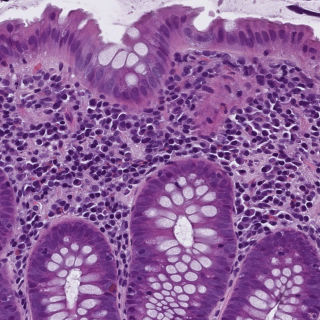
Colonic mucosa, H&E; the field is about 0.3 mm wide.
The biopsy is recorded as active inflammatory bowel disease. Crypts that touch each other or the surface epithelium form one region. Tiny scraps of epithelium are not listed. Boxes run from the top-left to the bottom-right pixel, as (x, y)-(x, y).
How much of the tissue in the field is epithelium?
About 45%.
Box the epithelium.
(0, 5)-(319, 107)
(0, 169)-(23, 319)
(27, 219)-(120, 319)
(125, 159)-(237, 319)
(221, 229)-(319, 319)